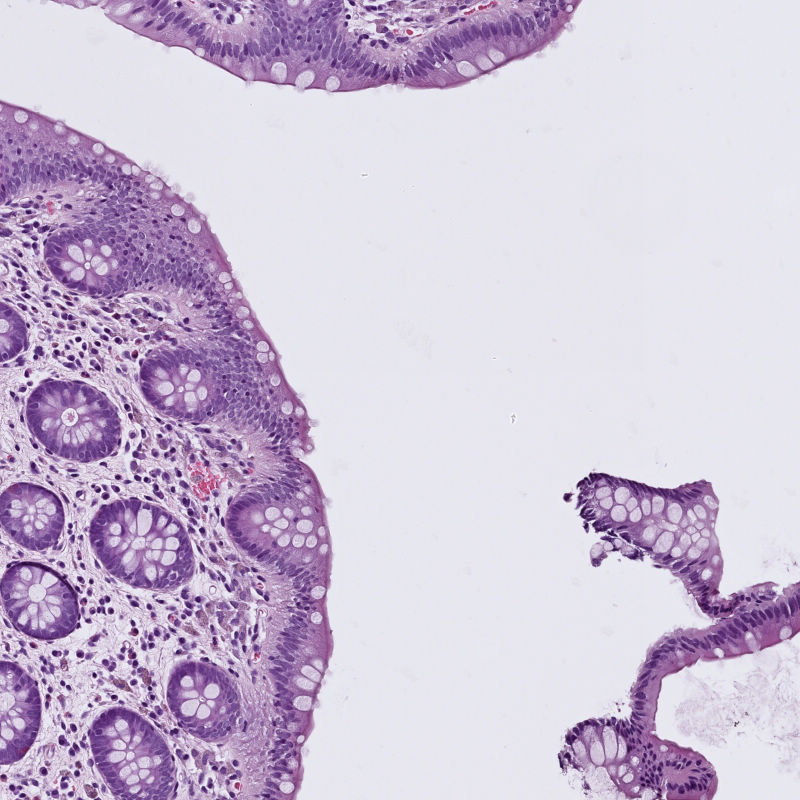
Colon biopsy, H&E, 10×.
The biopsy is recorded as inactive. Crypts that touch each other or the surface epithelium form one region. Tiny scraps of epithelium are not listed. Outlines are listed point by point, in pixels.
Epithelium:
0,100 0,206 36,192 70,194 80,217 45,247 52,274 94,299 158,294 189,314 195,327 186,341 154,350 139,387 159,413 222,427 256,455 254,484 228,509 226,528 280,593 261,649 268,694 250,705 223,670 186,661 169,679 167,701 187,732 242,754 251,788 241,799 296,799 334,647 334,554 324,494 303,460 315,447 307,409 203,215 104,142
43,0 101,7 136,34 188,50 249,83 293,86 310,75 307,90 330,93 466,84 554,41 582,1 509,0 442,27 403,52 385,54 349,29 345,0 255,0 246,22 230,29 214,25 184,0
0,301 0,363 17,356 28,345 29,338 25,321 14,308
42,382 26,406 33,435 49,451 73,462 89,464 109,456 123,431 115,405 78,380
18,482 0,496 0,523 17,544 33,551 44,550 60,537 66,522 64,506 55,493 42,485
99,510 89,527 89,541 113,576 133,588 164,593 192,579 196,557 176,516 138,498 116,500
594,473 579,486 582,518 643,549 717,622 678,629 657,643 632,690 629,715 591,718 569,729 558,766 564,773 604,769 629,799 712,799 719,782 712,764 656,732 663,679 699,661 730,660 799,633 799,582 779,595 753,586 723,597 724,560 715,532 720,502 708,481 664,488
15,562 0,582 2,604 13,626 43,642 69,635 79,620 78,595 66,576 42,562
14,662 0,662 0,766 24,757 43,724 37,683
103,712 91,727 90,748 117,799 170,799 176,769 165,739 129,709 113,707
Epithelium makes up about 60% of the tissue, in 10 regions, 8 cut by the border.